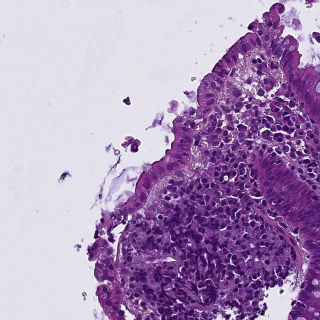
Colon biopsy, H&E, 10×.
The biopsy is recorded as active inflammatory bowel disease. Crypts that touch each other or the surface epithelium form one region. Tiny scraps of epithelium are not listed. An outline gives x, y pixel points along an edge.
Epithelium:
(283, 4) (274, 4) (263, 14) (261, 21) (255, 20) (248, 26) (247, 33) (227, 51) (200, 83) (196, 96) (197, 106) (186, 109) (173, 120) (173, 139) (165, 155) (147, 167) (126, 200) (112, 211) (101, 214) (100, 221) (95, 226) (95, 241) (88, 248) (87, 255) (88, 259) (95, 263) (95, 293) (109, 319) (127, 319) (119, 289) (118, 268) (110, 247) (115, 237) (113, 230) (126, 225) (133, 214) (143, 207) (151, 189) (157, 183) (177, 174) (191, 161) (196, 130) (207, 120) (224, 90) (233, 85) (244, 64) (253, 56) (265, 56) (276, 61) (310, 118) (319, 128) (319, 68) (308, 62) (304, 63) (297, 40) (284, 33) (285, 26) (281, 17) (285, 11)
(262, 155) (257, 177) (264, 196) (298, 232) (308, 253) (305, 281) (288, 319) (319, 319) (319, 196) (278, 157)
Epithelium makes up about 30% of the tissue, in 2 regions, 2 cut by the border.